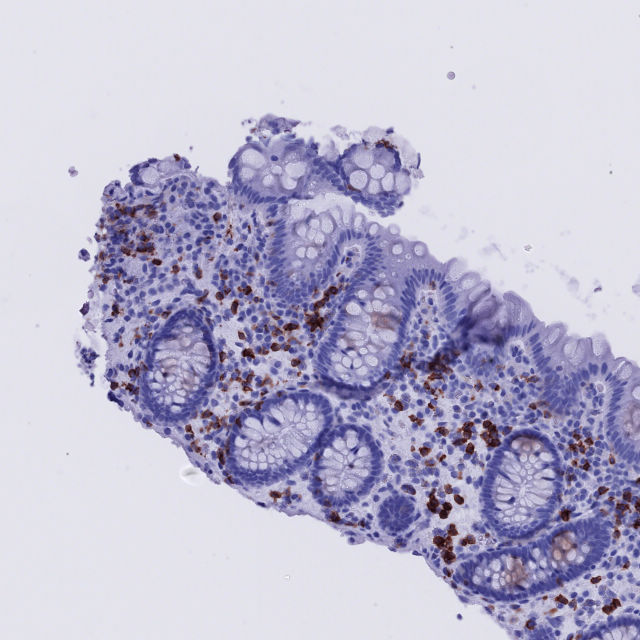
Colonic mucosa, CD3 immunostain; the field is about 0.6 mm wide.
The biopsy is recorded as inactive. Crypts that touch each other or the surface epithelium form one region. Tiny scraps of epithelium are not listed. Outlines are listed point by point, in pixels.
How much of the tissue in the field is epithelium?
About 45%.
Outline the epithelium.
249,130 229,163 231,189 268,228 268,281 275,296 303,303 331,279 347,248 362,251 314,360 324,388 352,399 375,394 402,354 419,296 432,291 476,375 490,375 508,344 523,344 539,375 539,403 553,417 568,416 586,386 603,383 606,437 618,459 639,467 639,366 616,357 609,343 569,335 560,323 547,325 517,294 498,294 479,273 461,272 458,260 439,261 423,242 352,211 345,224 338,206 292,217 299,201 327,192 392,215 411,188 411,172 390,142 365,139 343,152 331,143 320,154 294,131 298,120 273,114
192,166 187,158 174,153 164,159 154,157 135,164 128,171 128,177 141,189 158,191 189,172
191,309 181,310 167,320 150,343 142,367 142,401 158,420 167,424 195,417 219,375 214,336 201,316
233,422 224,451 226,469 236,484 265,487 311,464 314,498 336,513 367,496 380,480 384,460 374,436 356,423 338,424 322,395 281,391
406,496 390,497 379,508 379,523 391,535 397,535 407,530 415,520 416,508 413,500
532,429 512,432 494,453 480,493 491,528 512,540 526,540 547,528 564,490 557,447
610,524 597,517 560,526 528,546 481,552 459,566 457,579 473,592 500,602 520,601 560,588 603,558 611,543
563,623 557,618 552,618 533,628 523,639 560,639 564,628
639,618 621,616 594,627 580,639 639,639